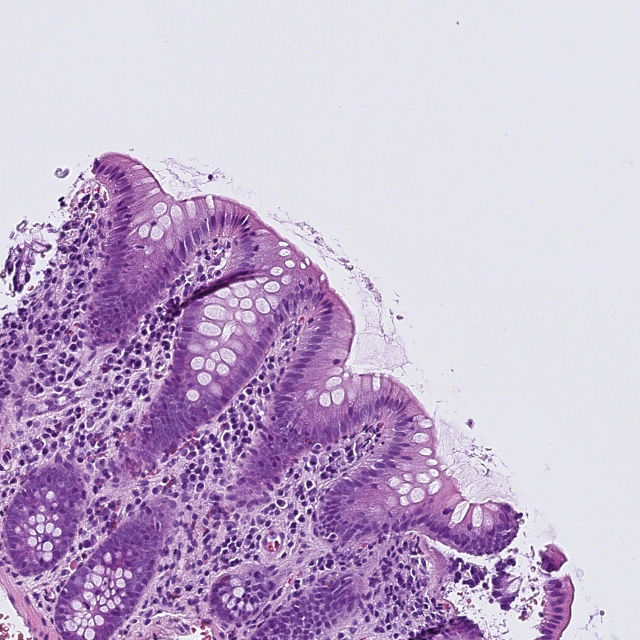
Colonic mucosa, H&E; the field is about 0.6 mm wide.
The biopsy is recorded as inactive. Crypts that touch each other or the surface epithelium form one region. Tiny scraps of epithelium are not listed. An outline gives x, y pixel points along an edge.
Epithelium makes up about 50% of the tissue, in 8 regions, 4 cut by the border.
Epithelium:
(95, 159) (91, 169) (108, 192) (109, 221) (87, 316) (91, 345) (106, 348) (130, 337) (202, 245) (232, 242) (230, 269) (184, 304) (171, 372) (119, 454) (120, 482) (137, 478) (210, 422) (256, 373) (282, 329) (306, 317) (237, 478) (239, 505) (265, 502) (284, 472) (313, 448) (382, 422) (385, 443) (321, 499) (314, 524) (321, 536) (345, 544) (420, 532) (478, 557) (508, 547) (519, 527) (514, 510) (503, 502) (467, 501) (437, 453) (432, 418) (409, 389) (382, 373) (347, 368) (355, 321) (318, 266) (238, 202) (217, 195) (176, 200) (138, 160) (115, 152)
(69, 463) (45, 465) (31, 474) (5, 512) (6, 552) (24, 576) (53, 568) (75, 540) (86, 489)
(173, 502) (157, 498) (71, 576) (55, 607) (62, 639) (110, 639) (135, 612) (155, 576)
(273, 565) (250, 564) (221, 577) (212, 586) (209, 597) (213, 613) (232, 624) (256, 615) (279, 584) (279, 572)
(365, 587) (349, 574) (324, 577) (307, 594) (283, 606) (250, 639) (322, 639) (360, 613)
(429, 639) (482, 639) (484, 636) (478, 624) (465, 616) (455, 616) (450, 620) (446, 632) (432, 633)
(510, 557) (497, 564) (492, 579) (493, 595) (500, 606) (506, 610) (510, 608) (517, 597) (520, 581) (510, 571) (515, 564) (515, 561)
(553, 545) (548, 545) (539, 554) (545, 577) (544, 602) (537, 627) (539, 635) (534, 639) (560, 639) (572, 616) (575, 596) (573, 582) (566, 574) (561, 577) (551, 574) (559, 571) (567, 558)